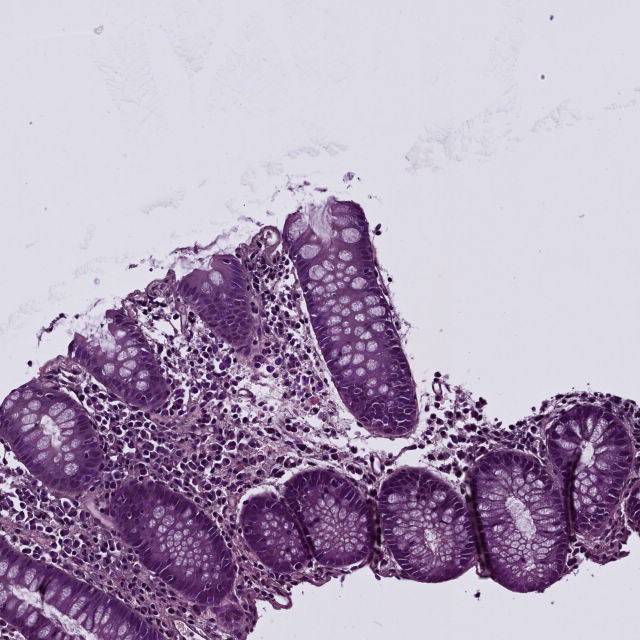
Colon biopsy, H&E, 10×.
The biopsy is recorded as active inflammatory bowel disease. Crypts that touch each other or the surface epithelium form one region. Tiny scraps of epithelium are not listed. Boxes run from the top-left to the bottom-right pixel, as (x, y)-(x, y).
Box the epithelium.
(167, 253)-(256, 355)
(281, 198)-(420, 440)
(0, 381)-(103, 495)
(67, 307)-(170, 411)
(101, 481)-(244, 631)
(241, 405)-(636, 594)
(626, 481)-(639, 536)
(0, 535)-(166, 639)
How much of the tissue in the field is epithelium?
About 50%.